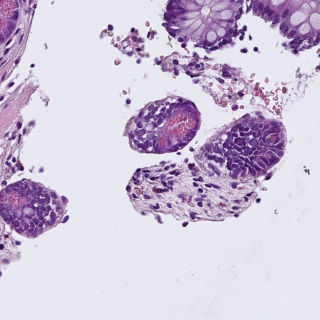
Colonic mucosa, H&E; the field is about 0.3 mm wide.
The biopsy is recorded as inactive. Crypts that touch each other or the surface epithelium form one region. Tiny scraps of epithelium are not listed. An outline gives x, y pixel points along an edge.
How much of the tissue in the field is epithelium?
About 40%.
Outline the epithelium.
(23, 0) (0, 0) (0, 45) (12, 36) (22, 15)
(201, 114) (192, 102) (182, 98) (173, 102) (157, 100) (147, 103) (125, 124) (124, 134) (132, 149) (141, 154) (174, 153) (194, 139) (201, 126)
(163, 17) (170, 36) (207, 52) (229, 45) (248, 13) (269, 22) (296, 48) (319, 44) (319, 0) (169, 0)
(280, 123) (261, 114) (246, 113) (211, 138) (200, 151) (206, 159) (225, 167) (235, 179) (259, 177) (284, 155) (287, 140)
(0, 191) (0, 217) (25, 237) (37, 237) (70, 218) (66, 208) (68, 198) (41, 182) (21, 180)